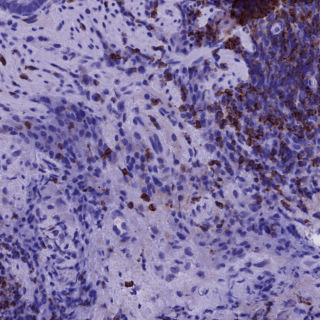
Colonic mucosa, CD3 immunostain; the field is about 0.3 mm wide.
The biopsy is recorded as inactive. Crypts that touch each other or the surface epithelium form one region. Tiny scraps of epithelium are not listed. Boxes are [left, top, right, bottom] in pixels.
Epithelium:
[0, 0, 48, 15]
Epithelium makes up under 5% of the tissue, in 1 region, 1 cut by the border.